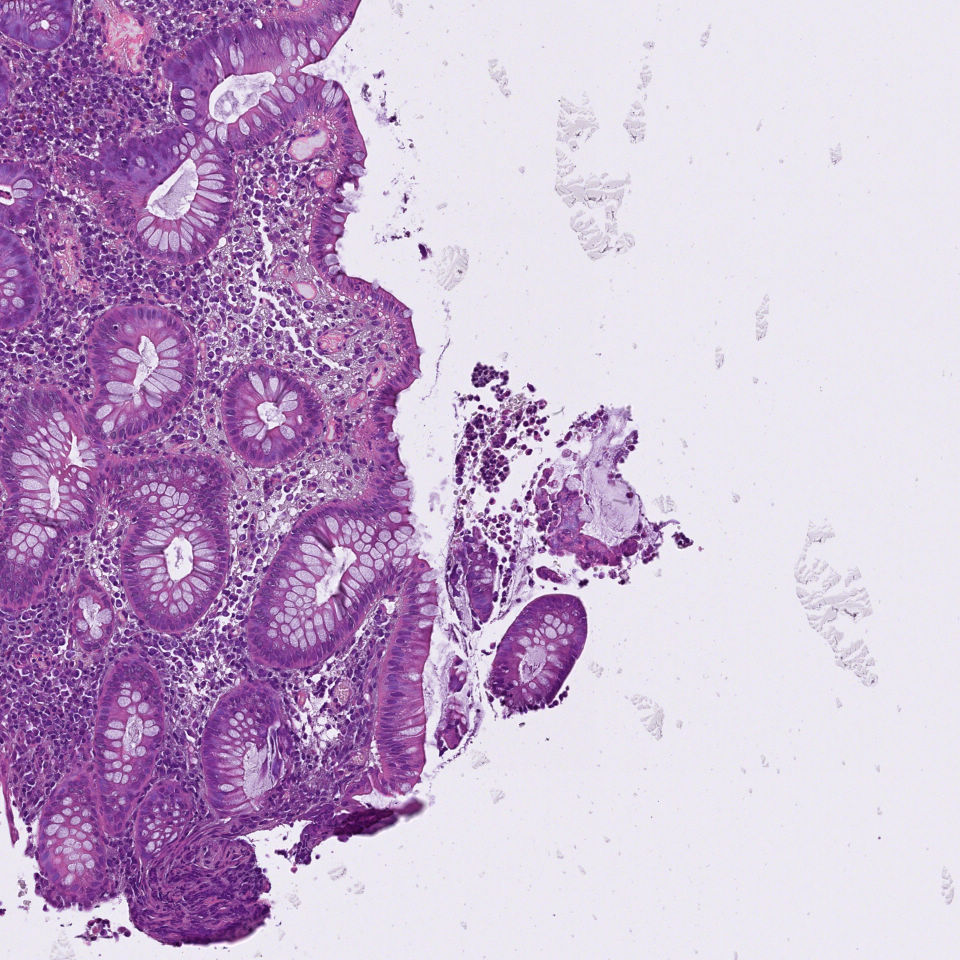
Colon biopsy, H&E, 10×.
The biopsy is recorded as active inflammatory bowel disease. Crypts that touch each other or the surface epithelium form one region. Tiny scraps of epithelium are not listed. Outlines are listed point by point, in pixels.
Epithelium makes up about 45% of the tissue, in 16 regions, 6 cut by the border.
Epithelium:
0,57 0,109 1,109 8,102 12,87 10,74 5,66 4,61
0,0 0,31 12,39 48,51 64,42 71,32 74,0
318,0 301,11 221,27 176,53 164,68 176,124 122,145 103,145 95,157 71,165 67,175 108,225 143,255 186,264 208,254 229,229 238,193 238,155 266,146 309,118 321,121 337,139 339,163 312,219 309,259 327,285 390,332 398,349 366,405 362,435 371,460 366,487 354,497 316,506 291,528 259,588 246,632 255,660 294,670 340,649 376,602 399,599 398,625 378,677 379,765 343,798 347,811 357,815 366,805 355,796 374,790 387,797 406,795 421,780 427,760 425,666 441,588 437,571 409,547 415,533 413,486 393,428 400,394 422,372 413,312 378,283 349,275 340,263 339,240 353,211 344,184 359,189 367,146 343,86 303,70 328,56 349,29 361,0; excluding 350,550 355,555 356,559 347,567 342,565 338,569 341,574 341,578 336,591 332,593 325,602 318,604 316,585 326,575 332,575 334,573 333,567 337,561 333,551 334,548 339,546 343,549; excluding 191,160 195,167 197,189 189,209 183,216 175,219 167,219 151,212 147,207 151,194 187,160; excluding 273,75 270,88 235,121 216,119 210,113 211,94 226,78 265,72
26,162 0,164 0,328 4,330 26,324 41,301 30,254 11,231 35,214 46,191 43,172
124,306 105,314 90,338 94,394 85,409 57,388 37,387 8,414 0,600 16,608 33,602 68,542 89,533 107,504 130,522 120,577 131,605 154,629 180,632 205,614 230,571 233,483 210,455 111,454 112,445 181,409 198,369 178,318 160,307; excluding 175,538 187,540 192,548 192,556 190,558 192,569 179,580 173,580 170,577 165,550
255,362 244,366 226,388 221,405 223,433 240,457 267,468 294,457 315,441 325,421 325,405 307,383 284,370
538,489 533,499 537,516 536,530 552,555 573,555 584,570 594,566 617,568 624,559 634,555 640,548 638,535 617,544 607,544 585,534 581,495 578,490 570,487 568,480 556,492 549,492 544,487
82,572 69,593 70,606 63,619 63,631 70,634 83,650 94,653 109,642 117,618 106,589 90,573
476,533 463,539 455,550 455,558 463,569 471,610 483,624 490,619 495,606 499,559 486,540
570,594 548,594 531,602 499,644 488,686 516,714 549,704 580,657 588,618 582,602
0,761 0,787 5,802 11,841 15,843 20,836 14,825 15,821 11,801 11,772 9,765 5,761
137,658 121,662 104,686 92,765 60,785 42,810 36,859 52,888 71,899 106,892 105,832 124,828 166,738 160,680
257,682 241,684 220,700 202,738 207,800 224,821 270,812 284,797 294,769 294,744 281,702
453,709 447,712 444,722 445,726 439,730 436,735 437,746 442,753 447,748 454,749 457,747 462,736 468,731 468,726 464,722 463,716
459,656 456,656 453,659 452,664 448,671 447,689 449,692 453,694 462,691 468,679 468,675 465,671 462,672 459,671 459,667 464,662
173,782 157,787 138,812 135,846 144,863 175,847 195,822 196,809 192,799